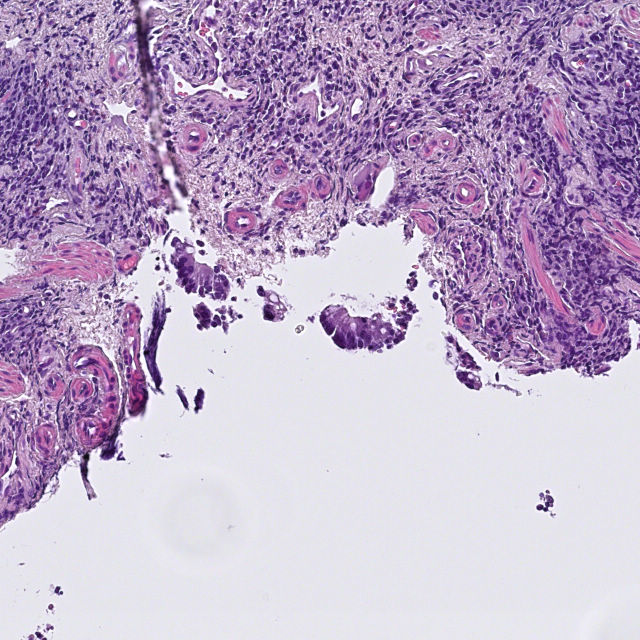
Colon biopsy, H&E, 10×.
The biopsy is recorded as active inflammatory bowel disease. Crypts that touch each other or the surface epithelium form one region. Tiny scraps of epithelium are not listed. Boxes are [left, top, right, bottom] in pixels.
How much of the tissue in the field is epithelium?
Under 5%.
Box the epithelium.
[171, 238, 230, 301]
[192, 302, 222, 330]
[257, 286, 287, 321]
[319, 305, 394, 351]